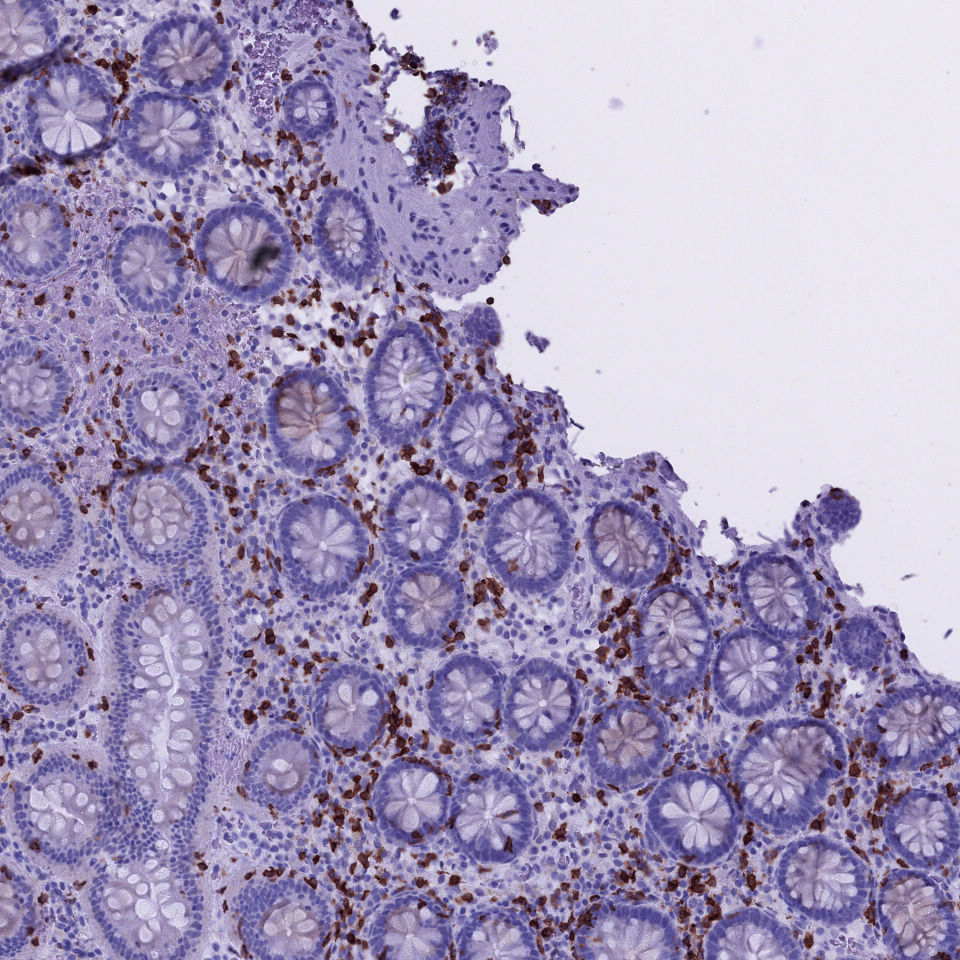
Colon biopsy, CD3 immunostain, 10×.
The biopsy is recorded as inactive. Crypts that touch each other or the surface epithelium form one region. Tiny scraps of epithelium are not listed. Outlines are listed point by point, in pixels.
Epithelium makes up about 50% of the tissue, in 37 regions, 13 cut by the border.
Epithelium:
0,0 0,79 42,74 24,105 31,139 44,156 61,164 96,157 108,143 115,116 104,81 96,71 60,55 59,25 45,0
195,14 176,15 149,31 140,63 144,79 159,89 134,99 119,131 128,158 156,177 188,175 205,164 216,145 211,121 191,97 218,91 233,49 229,35
307,78 288,89 283,101 283,114 290,129 301,138 321,139 335,127 337,106 323,79
22,184 0,197 0,269 9,275 42,278 67,262 72,227 48,189
138,224 127,229 118,240 110,260 110,278 133,309 144,314 164,314 175,306 185,290 185,254 180,243 161,227
218,209 196,240 201,268 212,284 236,299 270,302 288,283 294,268 295,252 289,235 272,213 259,206 235,204
335,188 324,196 314,220 316,246 333,277 362,286 376,276 381,261 374,221 363,199 346,188
1,344 0,417 21,430 39,430 54,424 65,412 71,397 72,379 55,355 27,340
151,370 134,382 122,413 135,439 150,452 165,456 179,451 196,434 201,395 181,374
293,370 277,381 267,399 269,439 289,470 323,473 340,465 351,451 353,409 342,388 325,373
403,322 388,330 367,368 364,393 368,422 379,441 410,451 428,436 445,396 446,377 421,328
476,306 463,322 466,339 469,344 477,347 496,346 502,336 499,317 495,310 490,307
168,466 121,488 117,530 153,572 109,606 101,653 73,616 55,608 18,614 0,638 1,674 26,703 65,712 98,691 98,744 49,751 12,783 8,818 30,853 80,883 94,932 115,959 199,959 210,937 207,859 222,792 233,789 256,809 286,815 308,799 322,767 316,746 297,730 240,735 227,726 229,629 215,534 199,488
36,461 0,476 0,565 41,582 66,575 74,565 81,518 67,488
312,495 284,512 279,543 290,585 326,599 345,593 358,580 369,558 369,539 346,504
417,477 398,486 383,512 381,537 386,553 396,563 411,567 389,588 384,615 405,644 435,649 451,639 466,606 463,582 435,564 454,546 462,510 447,488
482,391 462,395 448,411 439,433 441,454 448,466 474,480 504,469 518,438 505,405
529,488 510,494 492,509 484,545 493,569 508,586 539,594 557,587 575,558 575,533 554,497
598,506 585,532 596,569 619,587 637,588 654,582 667,562 667,542 658,524 647,512 612,500
835,488 820,500 820,521 833,533 850,532 860,520 859,504 843,489
672,585 653,591 636,611 632,652 635,671 647,687 679,700 703,683 713,630 700,601
784,554 759,553 742,567 741,602 753,626 728,633 712,667 714,692 740,717 765,715 790,696 797,671 786,644 812,635 823,615 805,572
858,615 839,626 836,645 848,665 858,670 868,670 880,663 886,640 873,619
343,663 330,670 316,689 313,719 326,741 340,751 355,753 382,734 389,701 374,672
376,785 379,825 394,841 415,844 446,831 467,855 500,864 518,857 532,839 528,797 520,781 498,767 473,770 453,792 438,767 409,757 389,765
427,685 430,724 455,742 489,735 502,718 515,744 530,753 547,752 569,733 579,710 573,678 561,666 538,657 513,675 505,700 501,678 491,663 469,654 448,661
622,699 594,717 584,753 594,776 613,786 631,787 655,775 667,751 668,730 653,703
841,736 821,720 780,719 746,737 732,762 731,789 699,771 670,776 647,803 646,845 653,851 658,836 686,861 706,865 734,845 742,810 778,832 805,826 845,769
958,686 911,684 883,696 864,729 879,763 890,770 912,771 933,763 957,742
0,862 0,959 8,959 32,941 39,915 33,885 23,874
227,891 223,915 233,943 257,959 320,959 331,939 329,898 315,885 290,876 259,877
446,913 421,895 395,899 372,924 372,955 375,959 444,959 452,942
793,843 776,870 776,882 786,904 830,926 854,921 867,895 866,874 860,861 847,848 823,836
908,789 893,800 884,818 886,839 913,870 894,871 881,882 877,913 883,941 898,959 953,959 959,945 954,906 920,871 945,864 958,851 959,819 939,794
460,931 458,959 541,959 534,936 524,923 500,909 477,912
576,928 577,959 681,959 674,925 651,907 597,903 582,914
705,942 706,959 801,959 800,949 790,929 767,913 753,908 729,913 713,928